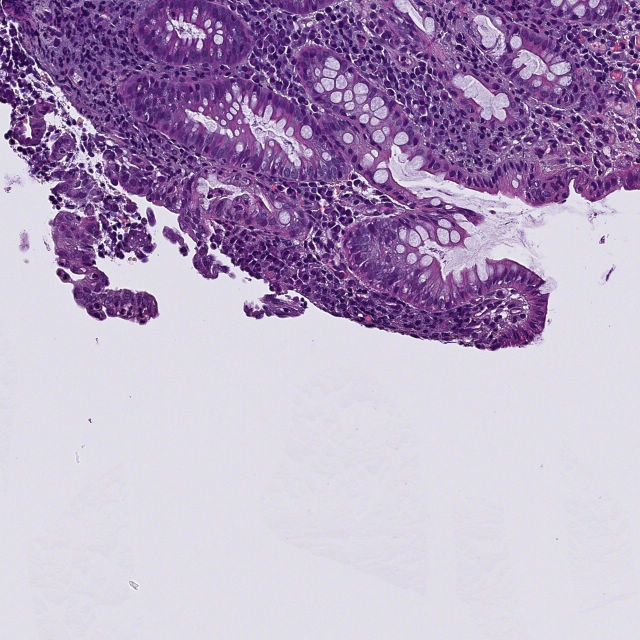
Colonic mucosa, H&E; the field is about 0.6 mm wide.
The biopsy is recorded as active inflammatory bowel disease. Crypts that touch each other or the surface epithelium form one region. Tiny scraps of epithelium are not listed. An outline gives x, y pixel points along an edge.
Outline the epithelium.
(42, 98) (38, 98) (35, 104) (28, 110) (28, 117) (26, 119) (20, 120) (14, 124) (11, 133) (12, 136) (22, 146) (34, 147) (39, 145) (42, 141) (47, 127) (45, 116) (55, 109) (53, 104) (46, 102)
(123, 88) (128, 108) (142, 123) (218, 164) (180, 186) (145, 176) (132, 164) (124, 164) (115, 151) (108, 149) (102, 156) (106, 162) (103, 172) (113, 185) (177, 215) (182, 232) (195, 243) (192, 263) (204, 278) (213, 280) (225, 271) (209, 252) (208, 221) (299, 237) (308, 226) (305, 212) (293, 192) (282, 191) (274, 183) (334, 182) (355, 170) (409, 208) (392, 217) (359, 223) (349, 231) (343, 248) (353, 271) (366, 283) (425, 310) (448, 310) (494, 290) (517, 292) (527, 312) (519, 323) (490, 339) (496, 350) (527, 346) (543, 332) (549, 301) (545, 281) (511, 259) (489, 258) (482, 266) (445, 273) (440, 261) (425, 251) (426, 245) (434, 243) (445, 250) (460, 247) (469, 236) (464, 224) (477, 226) (481, 219) (469, 209) (420, 197) (393, 175) (393, 157) (400, 153) (409, 164) (418, 165) (417, 172) (446, 183) (520, 199) (536, 208) (560, 202) (572, 191) (592, 202) (622, 189) (639, 191) (639, 164) (598, 177) (572, 168) (549, 171) (528, 157) (511, 158) (486, 170) (460, 169) (425, 144) (393, 99) (341, 55) (318, 46) (300, 54) (296, 69) (313, 101) (324, 109) (322, 113) (312, 113) (240, 78) (187, 83) (142, 74)
(137, 24) (146, 50) (178, 66) (232, 66) (242, 62) (251, 49) (242, 21) (207, 0) (161, 0)
(267, 0) (283, 10) (299, 15) (317, 11) (338, 0)
(439, 71) (439, 78) (456, 102) (487, 131) (507, 136) (528, 123) (528, 115) (518, 100) (481, 71) (461, 63)
(461, 3) (459, 18) (469, 37) (487, 60) (497, 64) (515, 85) (540, 101) (564, 109) (582, 109) (592, 99) (591, 85) (558, 43) (511, 22) (495, 3) (485, 0)
(512, 0) (527, 9) (587, 24) (608, 22) (620, 10) (620, 0)
(61, 164) (43, 181) (54, 184) (47, 197) (56, 210) (53, 238) (57, 253) (78, 276) (73, 283) (77, 303) (95, 317) (128, 318) (139, 311) (143, 316) (154, 316) (157, 305) (153, 297) (110, 289) (108, 278) (97, 267) (93, 249) (99, 224) (96, 213) (105, 210) (109, 196) (106, 189) (82, 167)
(72, 132) (65, 133) (53, 145) (50, 157) (55, 162) (59, 162) (70, 152) (76, 150) (77, 139)
(308, 302) (298, 296) (287, 295) (284, 299) (267, 296) (263, 299) (263, 307) (260, 310) (247, 306) (244, 311) (247, 316) (256, 319) (272, 316) (282, 319) (296, 318) (304, 314) (308, 308)
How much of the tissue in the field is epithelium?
About 45%.